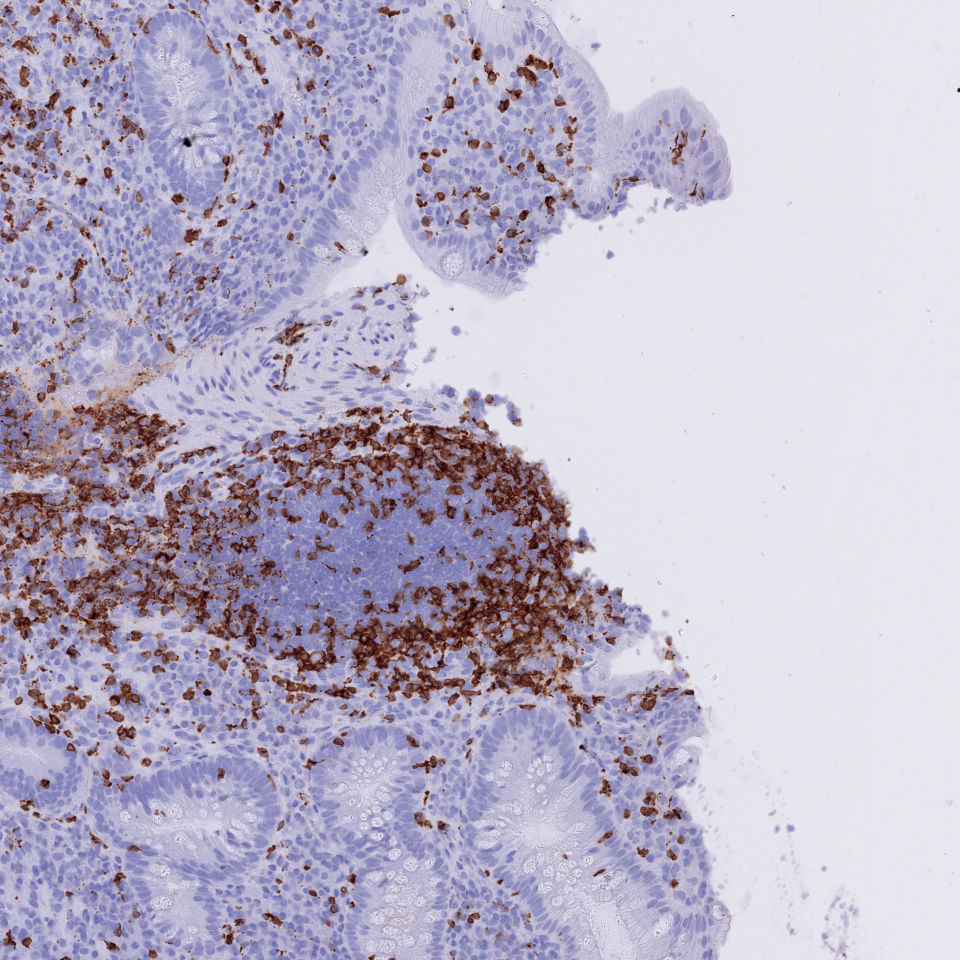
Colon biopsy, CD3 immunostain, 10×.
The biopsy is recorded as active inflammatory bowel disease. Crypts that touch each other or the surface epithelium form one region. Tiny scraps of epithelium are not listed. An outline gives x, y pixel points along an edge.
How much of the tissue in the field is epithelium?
About 30%.
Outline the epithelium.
(167, 9) (147, 20) (130, 54) (142, 137) (172, 198) (205, 212) (234, 161) (232, 81) (197, 17)
(205, 0) (218, 6) (225, 16) (238, 26) (253, 21) (259, 10) (258, 0)
(445, 23) (417, 16) (396, 30) (379, 123) (317, 209) (292, 257) (291, 270) (251, 304) (243, 326) (257, 327) (309, 296) (357, 255) (365, 255) (368, 241) (391, 214) (410, 248) (440, 279) (494, 299) (525, 288) (522, 273) (484, 236) (431, 230) (419, 216) (422, 136) (454, 78) (454, 41)
(453, 0) (484, 61) (500, 68) (537, 57) (560, 82) (575, 121) (565, 202) (576, 217) (615, 218) (629, 205) (629, 191) (642, 185) (695, 193) (704, 205) (731, 195) (726, 141) (688, 91) (663, 90) (628, 114) (615, 111) (592, 65) (543, 5) (502, 0) (494, 9) (488, 0)
(690, 673) (682, 667) (674, 667) (670, 673) (653, 670) (643, 676) (627, 678) (612, 676) (611, 661) (625, 649) (632, 648) (646, 636) (651, 639) (654, 636) (652, 621) (644, 618) (630, 626) (616, 639) (601, 641) (592, 651) (592, 660) (584, 663) (579, 669) (579, 682) (582, 689) (591, 695) (631, 697) (650, 687) (663, 688) (688, 680)
(0, 717) (0, 790) (38, 812) (84, 800) (95, 830) (123, 859) (144, 935) (192, 958) (222, 958) (218, 890) (260, 864) (283, 815) (264, 765) (233, 751) (143, 774) (114, 747) (89, 779) (76, 746) (53, 725) (19, 712)
(329, 736) (309, 760) (322, 839) (355, 862) (349, 959) (449, 959) (451, 869) (423, 809) (431, 749) (396, 724)
(494, 720) (474, 757) (463, 843) (561, 959) (619, 959) (614, 928) (634, 959) (719, 959) (729, 908) (709, 879) (695, 909) (675, 900) (624, 837) (568, 720) (538, 704)
(692, 689) (665, 693) (652, 709) (656, 743) (662, 754) (667, 783) (674, 793) (696, 784) (702, 749) (687, 741) (693, 737) (703, 738) (707, 733) (704, 709)